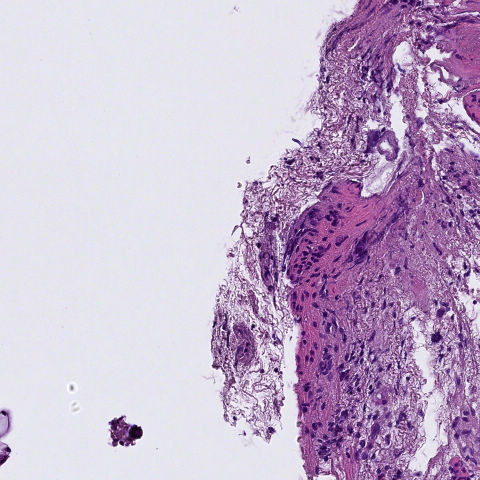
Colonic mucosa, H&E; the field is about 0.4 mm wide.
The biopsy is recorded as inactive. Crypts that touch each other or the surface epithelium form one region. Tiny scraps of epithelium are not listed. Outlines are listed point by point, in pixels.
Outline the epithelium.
There is no epithelium in this field.